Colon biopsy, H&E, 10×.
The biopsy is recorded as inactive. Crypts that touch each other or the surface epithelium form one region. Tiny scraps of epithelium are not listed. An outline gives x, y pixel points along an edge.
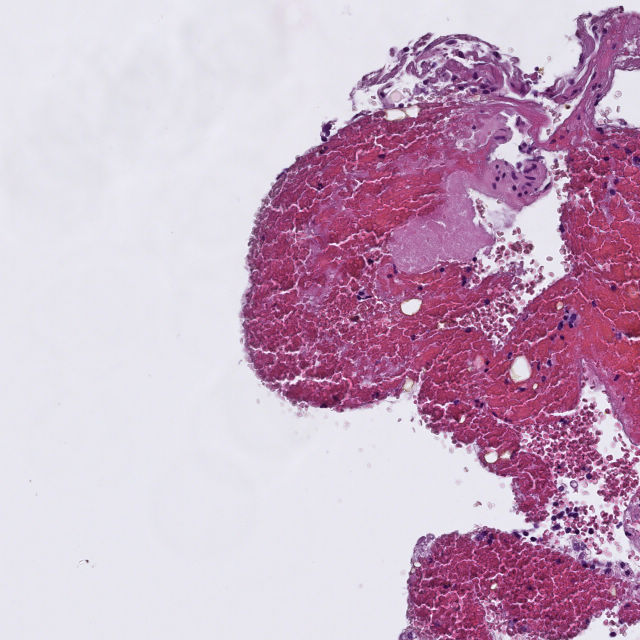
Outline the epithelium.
There is no epithelium in this field.